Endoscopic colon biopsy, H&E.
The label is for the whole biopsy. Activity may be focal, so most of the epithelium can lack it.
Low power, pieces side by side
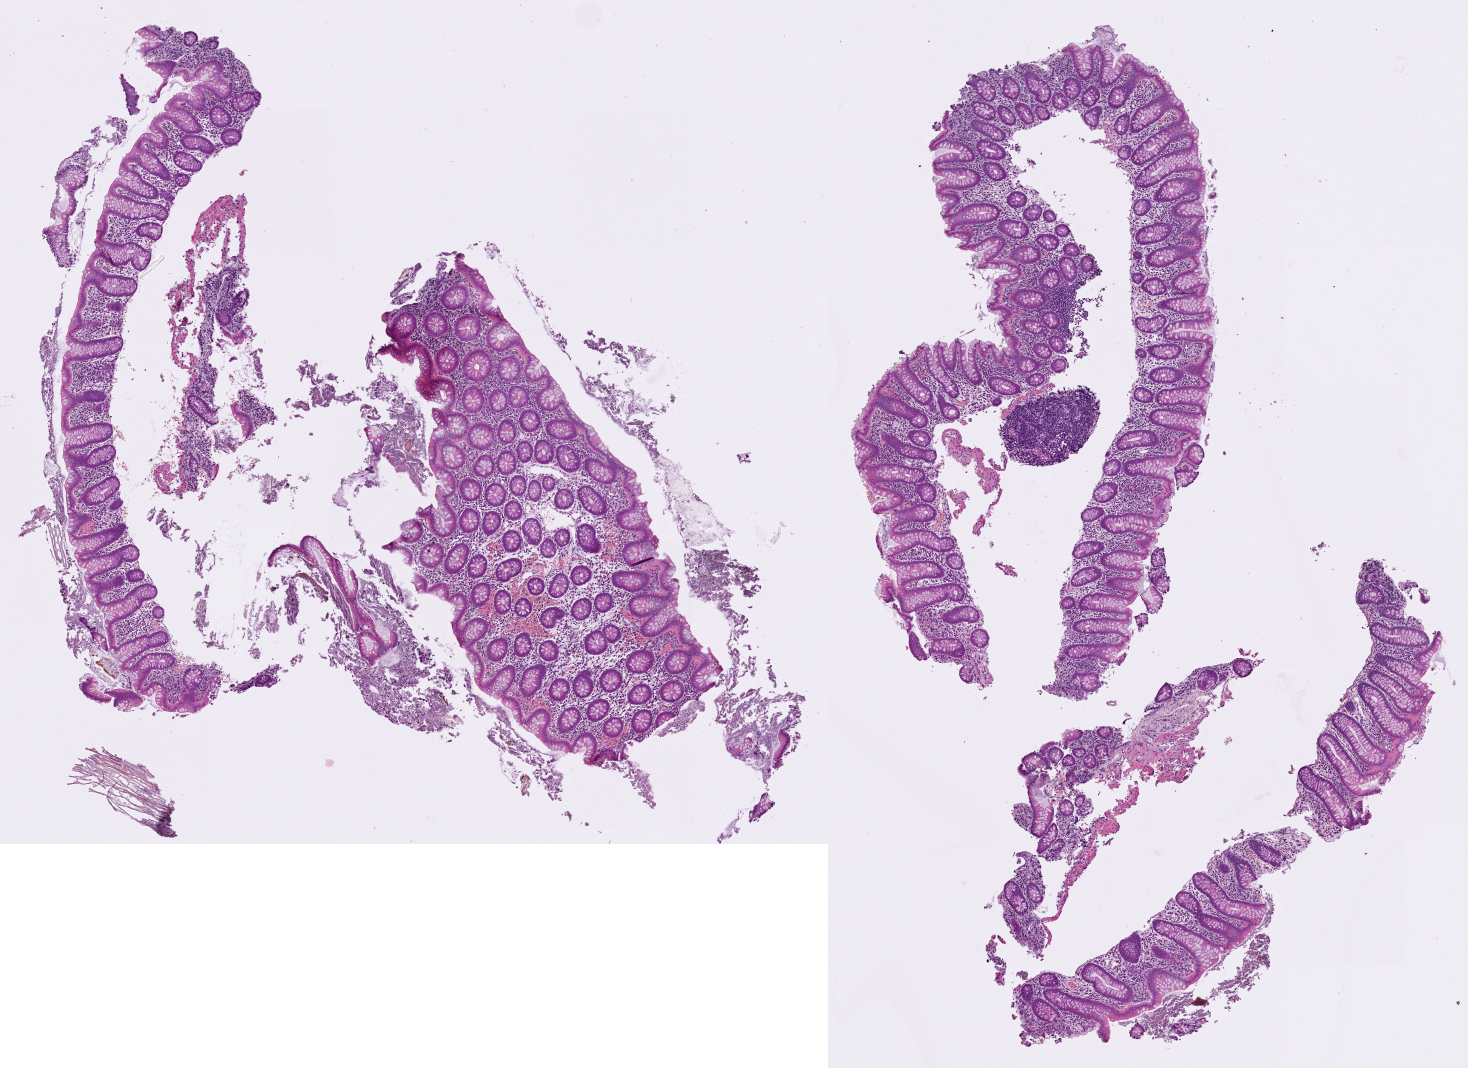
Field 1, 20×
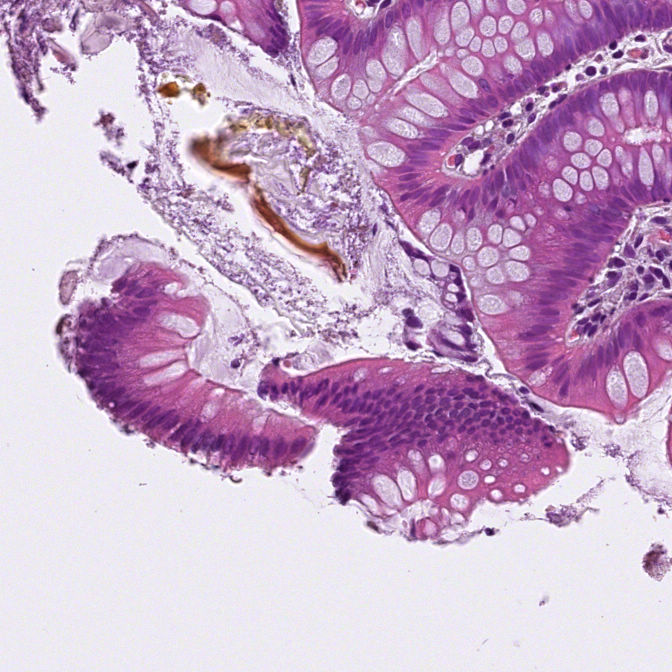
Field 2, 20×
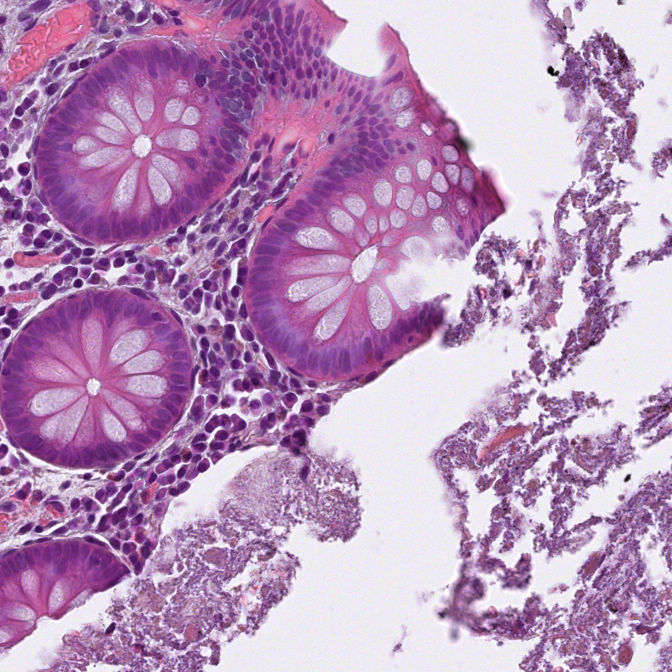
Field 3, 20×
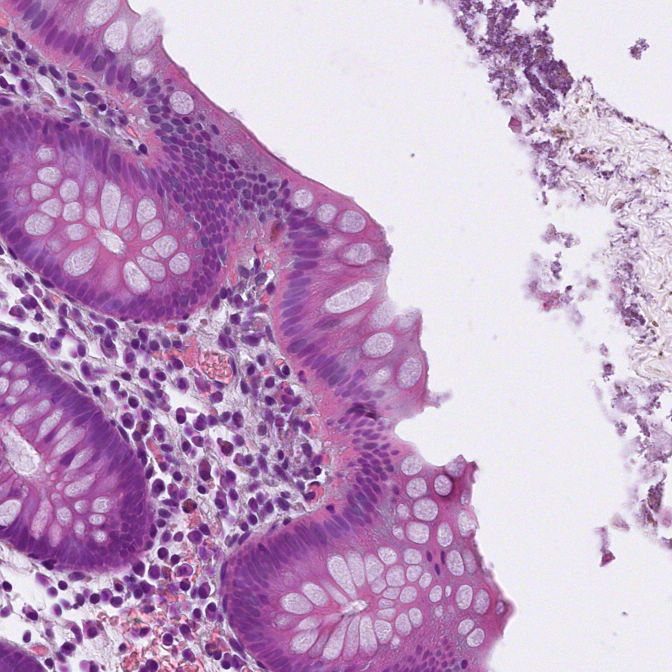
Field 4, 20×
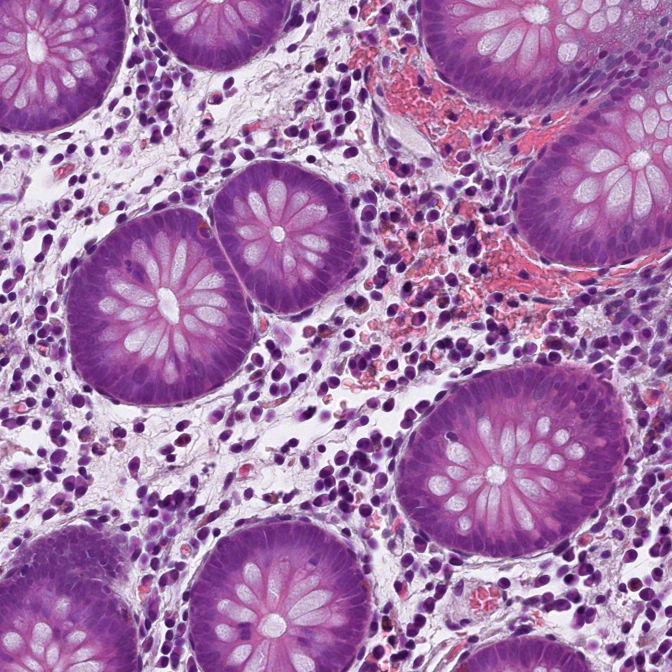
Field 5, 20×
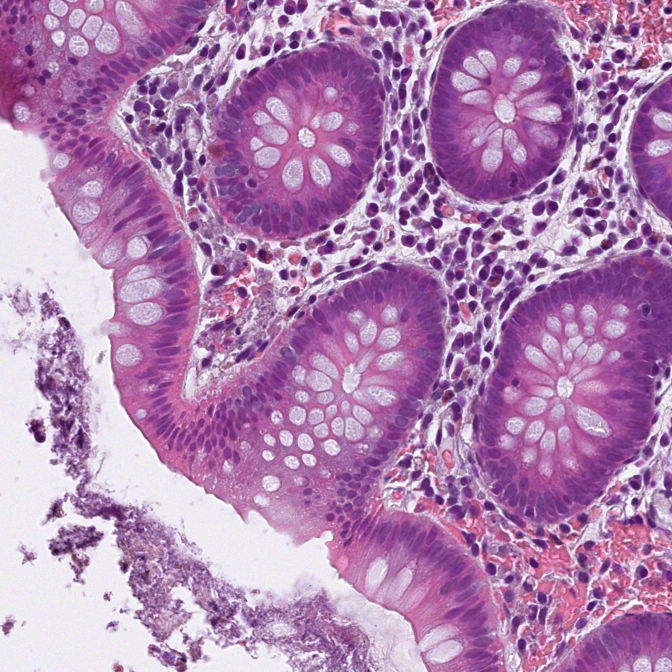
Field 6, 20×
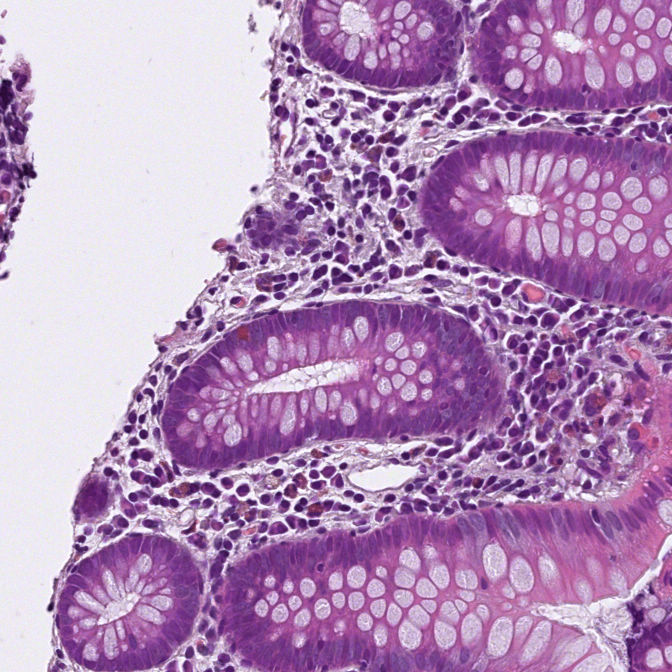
Colonic mucosa without active inflammation.